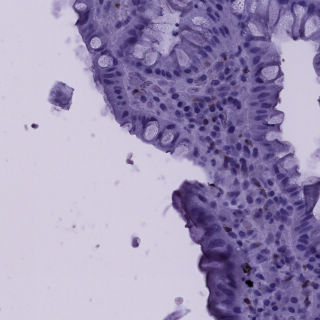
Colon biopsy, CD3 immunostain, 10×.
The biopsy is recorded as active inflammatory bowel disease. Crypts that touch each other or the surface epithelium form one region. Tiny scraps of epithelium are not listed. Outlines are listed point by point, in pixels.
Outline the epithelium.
69,0 94,82 117,123 142,143 190,162 207,178 217,169 213,159 177,124 148,111 133,97 125,70 166,81 182,80 205,71 242,43 251,60 246,133 293,206 291,239 319,277 319,175 301,169 296,147 284,137 285,115 279,108 284,73 278,49 283,41 309,44 319,76 319,3 129,0 126,26 111,39 97,20 97,0
183,181 173,191 170,206 184,223 190,242 199,248 197,269 208,292 205,310 212,319 245,319 238,297 239,250 204,187
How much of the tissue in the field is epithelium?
About 55%.